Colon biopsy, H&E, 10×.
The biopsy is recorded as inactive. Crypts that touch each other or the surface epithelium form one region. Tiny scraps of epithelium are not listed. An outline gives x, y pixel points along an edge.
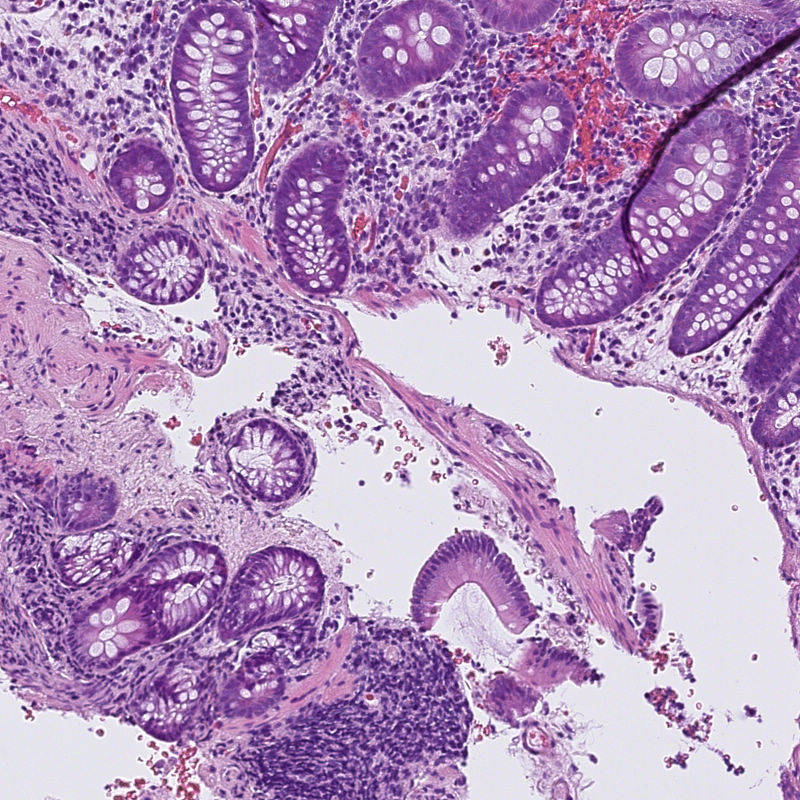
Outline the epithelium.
(211, 4) (181, 26) (170, 91) (192, 173) (202, 187) (220, 194) (238, 187) (255, 161) (248, 97) (254, 36) (240, 10)
(338, 0) (254, 0) (257, 66) (266, 87) (284, 92) (305, 76) (318, 56)
(458, 13) (439, 0) (412, 0) (377, 19) (358, 52) (366, 94) (393, 100) (450, 70) (465, 43)
(556, 83) (536, 80) (515, 92) (462, 158) (447, 192) (446, 226) (456, 240) (482, 233) (563, 161) (577, 117)
(472, 0) (476, 10) (483, 19) (493, 27) (509, 33) (530, 31) (544, 24) (553, 15) (562, 1)
(738, 116) (713, 109) (653, 159) (615, 222) (543, 280) (536, 296) (543, 323) (560, 330) (607, 322) (718, 228) (750, 159)
(799, 0) (646, 15) (617, 47) (618, 76) (634, 96) (654, 104) (711, 101) (783, 52) (799, 60)
(799, 119) (754, 203) (676, 314) (669, 337) (674, 354) (696, 354) (721, 341) (799, 262)
(146, 142) (137, 143) (122, 154) (110, 172) (111, 185) (123, 205) (143, 216) (161, 210) (175, 187) (170, 161)
(177, 230) (145, 235) (121, 255) (115, 274) (126, 293) (150, 305) (182, 303) (200, 289) (207, 262) (199, 246)
(318, 142) (294, 158) (282, 175) (273, 201) (273, 233) (291, 283) (309, 296) (326, 297) (342, 288) (351, 269) (350, 243) (340, 216) (350, 164) (335, 143)
(799, 272) (778, 297) (742, 369) (743, 381) (755, 392) (779, 381) (799, 359)
(799, 367) (760, 406) (752, 435) (763, 447) (774, 450) (799, 441)
(91, 471) (73, 475) (62, 488) (56, 518) (67, 534) (55, 540) (50, 551) (62, 581) (78, 590) (122, 577) (148, 547) (134, 530) (104, 527) (116, 514) (121, 495) (111, 478)
(257, 419) (245, 425) (228, 443) (226, 459) (235, 477) (261, 502) (274, 505) (292, 499) (299, 492) (307, 476) (307, 462) (298, 442) (283, 426) (269, 419)
(664, 506) (660, 499) (652, 496) (643, 507) (633, 513) (623, 509) (612, 511) (607, 517) (596, 519) (592, 523) (592, 528) (621, 550) (638, 551) (656, 521) (656, 517) (663, 512)
(325, 576) (309, 554) (273, 545) (250, 555) (230, 582) (228, 563) (218, 547) (180, 541) (77, 612) (66, 642) (79, 665) (102, 672) (194, 627) (226, 588) (219, 627) (238, 637) (318, 609) (326, 592)
(457, 532) (421, 569) (412, 591) (412, 619) (422, 631) (431, 630) (442, 603) (459, 588) (473, 583) (487, 596) (504, 627) (520, 634) (537, 618) (537, 611) (511, 558) (482, 531)
(598, 674) (574, 650) (564, 645) (555, 646) (547, 639) (528, 637) (528, 646) (515, 673) (502, 674) (492, 682) (486, 695) (486, 707) (491, 715) (508, 724) (535, 708) (541, 696) (540, 689) (560, 685) (568, 679) (578, 685) (591, 683) (599, 678)
(640, 590) (636, 610) (643, 625) (639, 635) (643, 644) (649, 645) (655, 641) (660, 631) (663, 612) (650, 591)
(183, 658) (171, 661) (160, 676) (137, 691) (131, 702) (131, 711) (140, 727) (167, 743) (178, 740) (192, 727) (207, 700) (209, 684) (204, 674)
(272, 649) (245, 660) (224, 684) (218, 706) (226, 717) (237, 721) (255, 719) (282, 701) (287, 687) (286, 673)
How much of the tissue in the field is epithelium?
About 30%.